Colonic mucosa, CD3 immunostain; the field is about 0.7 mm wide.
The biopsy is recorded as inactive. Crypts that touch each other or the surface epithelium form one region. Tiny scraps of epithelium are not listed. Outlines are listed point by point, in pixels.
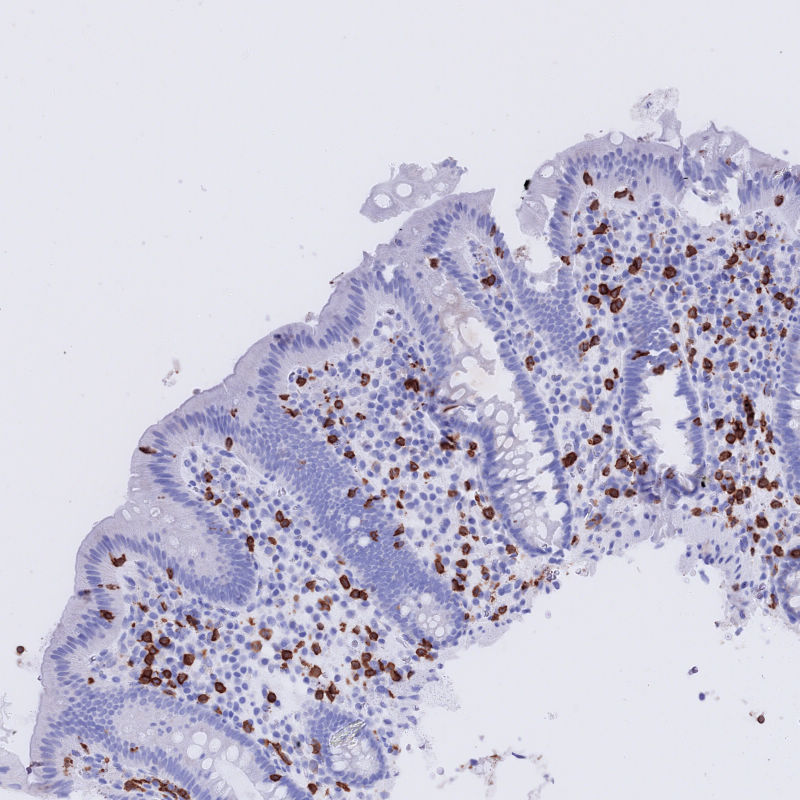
Epithelium makes up about 45% of the tissue, in 5 regions, 3 cut by the border.
Epithelium:
(799, 164) (763, 152) (738, 132) (713, 123) (684, 137) (673, 110) (660, 115) (661, 134) (655, 139) (648, 132) (636, 138) (624, 134) (616, 142) (612, 131) (586, 139) (547, 160) (524, 185) (516, 210) (520, 230) (543, 237) (551, 256) (558, 258) (540, 273) (525, 265) (531, 260) (527, 246) (508, 246) (491, 214) (492, 190) (447, 194) (416, 210) (388, 242) (380, 243) (373, 255) (367, 252) (336, 282) (313, 325) (288, 323) (259, 339) (221, 382) (142, 434) (130, 460) (126, 503) (99, 522) (76, 552) (73, 594) (39, 668) (41, 691) (28, 764) (0, 746) (0, 787) (41, 799) (69, 799) (76, 791) (70, 753) (80, 746) (107, 754) (115, 764) (166, 777) (191, 799) (238, 799) (225, 779) (212, 778) (223, 755) (261, 787) (257, 790) (264, 799) (315, 799) (220, 712) (153, 686) (101, 684) (89, 666) (90, 658) (121, 631) (124, 601) (117, 573) (133, 560) (153, 564) (185, 591) (217, 606) (242, 609) (253, 598) (257, 561) (222, 517) (189, 488) (183, 476) (185, 450) (218, 444) (305, 507) (333, 554) (356, 573) (390, 624) (423, 648) (457, 647) (471, 622) (462, 595) (427, 567) (405, 537) (404, 526) (287, 405) (289, 374) (359, 347) (383, 307) (406, 316) (429, 360) (429, 418) (442, 431) (480, 447) (488, 500) (515, 544) (530, 558) (561, 557) (573, 546) (575, 515) (560, 443) (537, 383) (469, 268) (464, 242) (475, 237) (491, 251) (561, 368) (578, 372) (586, 345) (571, 235) (586, 191) (617, 198) (654, 195) (680, 205) (690, 190) (703, 202) (718, 205) (729, 193) (727, 181) (735, 179) (743, 212) (773, 207) (796, 223); excluding (521, 415) (525, 416) (524, 420) (526, 422) (535, 423) (535, 427) (531, 433) (533, 436) (533, 441) (540, 443) (542, 446) (539, 453) (542, 455) (549, 453) (553, 456) (551, 462) (544, 467) (554, 475) (552, 487) (556, 491) (554, 503) (556, 505) (564, 504) (566, 506) (566, 510) (560, 521) (552, 521) (549, 518) (549, 514) (547, 512) (541, 516) (538, 516) (535, 511) (538, 507) (544, 505) (546, 493) (544, 491) (536, 491) (528, 487) (528, 484) (534, 480) (532, 476) (529, 476) (526, 479) (519, 480) (517, 478) (518, 476) (525, 475) (527, 473) (527, 465) (533, 457) (533, 454) (527, 450) (525, 442) (516, 436) (513, 431) (513, 426) (519, 423) (519, 418); excluding (470, 317) (479, 323) (483, 323) (484, 326) (493, 333) (493, 341) (497, 344) (496, 353) (502, 363) (503, 369) (513, 375) (510, 388) (514, 393) (512, 403) (500, 400) (496, 395) (486, 400) (465, 382) (455, 385) (451, 384) (451, 378) (453, 376) (458, 376) (461, 372) (466, 373) (468, 371) (462, 363) (466, 357) (475, 359) (477, 365) (489, 375) (494, 374) (495, 360) (484, 357) (481, 351) (482, 346) (480, 344) (472, 346) (464, 337) (463, 331) (467, 328)
(633, 292) (625, 322) (629, 347) (622, 360) (624, 430) (640, 457) (640, 492) (679, 502) (700, 496) (705, 487) (707, 440) (700, 399) (667, 310) (648, 292); excluding (667, 370) (678, 370) (675, 374) (676, 389) (673, 394) (675, 397) (682, 397) (685, 400) (689, 412) (686, 417) (675, 423) (676, 429) (683, 432) (686, 440) (685, 445) (688, 447) (687, 454) (690, 457) (688, 472) (678, 471) (675, 465) (663, 464) (659, 469) (655, 467) (657, 458) (663, 453) (663, 450) (653, 439) (649, 428) (659, 428) (661, 421) (657, 418) (646, 419) (644, 416) (645, 412) (652, 411) (650, 406) (642, 404) (644, 396) (650, 393) (645, 381) (651, 376) (662, 376)
(799, 305) (785, 343) (781, 380) (772, 410) (785, 487) (796, 499) (799, 499)
(799, 545) (785, 554) (776, 579) (782, 611) (792, 625) (799, 625)
(306, 710) (312, 749) (330, 773) (356, 789) (369, 789) (383, 780) (389, 764) (383, 746) (365, 724) (329, 704)